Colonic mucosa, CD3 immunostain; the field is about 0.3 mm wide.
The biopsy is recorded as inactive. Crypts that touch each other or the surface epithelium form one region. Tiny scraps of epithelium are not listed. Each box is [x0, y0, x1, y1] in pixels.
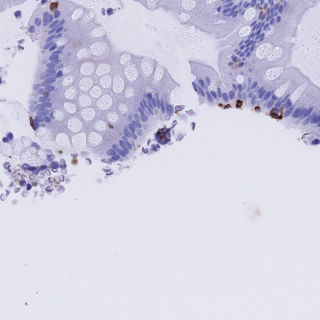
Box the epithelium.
[20, 0, 186, 175]
[126, 0, 319, 146]
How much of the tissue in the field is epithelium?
About 80%.